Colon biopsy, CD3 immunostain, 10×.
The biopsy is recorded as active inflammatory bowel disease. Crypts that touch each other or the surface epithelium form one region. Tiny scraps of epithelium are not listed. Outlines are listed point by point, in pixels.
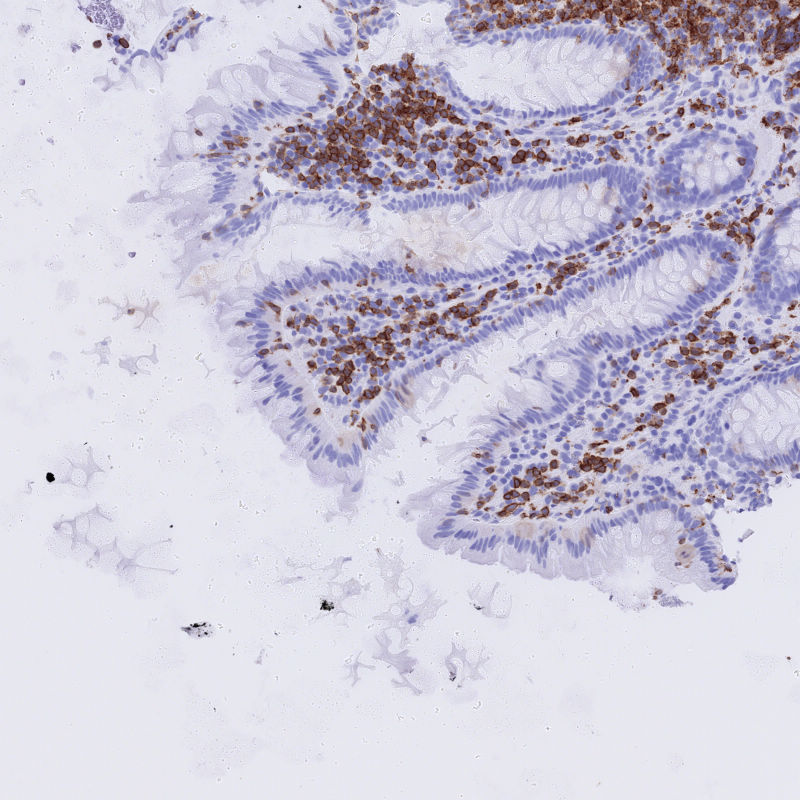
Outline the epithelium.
208,15 205,14 179,29 165,49 160,49 158,45 153,45 149,50 139,49 129,56 129,60 133,62 137,57 139,57 140,64 142,66 144,66 148,62 164,62 167,59 169,53 175,53 178,50 178,46 181,41 189,43 192,49 194,49 195,41 200,36 200,29 206,22 205,18
216,70 206,80 207,89 220,91 227,102 218,103 209,95 197,98 184,114 186,127 171,124 166,146 153,160 166,169 159,177 155,202 174,199 175,185 195,173 184,165 172,169 181,162 198,163 198,170 210,178 180,193 183,204 166,216 175,229 174,239 182,242 182,253 171,261 179,278 175,289 185,285 182,298 200,299 202,306 213,308 219,332 239,358 235,375 250,380 251,407 270,421 287,452 305,461 315,483 341,486 336,499 341,514 358,512 355,503 364,486 366,459 389,455 386,451 395,447 390,435 403,426 404,415 419,421 417,400 427,398 434,376 453,383 465,374 474,376 469,359 483,355 482,347 503,335 514,339 520,328 523,340 555,316 566,324 572,308 579,316 572,317 565,336 558,328 555,338 540,348 545,353 528,353 509,369 520,380 534,381 538,393 507,388 505,402 499,400 473,421 484,427 455,447 457,454 465,453 453,469 457,477 440,477 410,494 399,515 413,521 412,511 423,513 416,532 432,550 442,548 446,555 459,551 470,563 499,562 510,571 528,570 548,580 561,575 588,580 600,591 608,576 624,569 626,555 642,560 649,555 659,577 674,581 683,571 703,591 726,590 735,583 738,574 705,514 663,496 595,516 575,528 548,522 488,525 471,518 501,451 586,399 603,357 665,335 733,287 742,257 730,239 707,232 701,224 559,292 525,299 395,377 349,431 337,432 327,423 306,380 281,355 286,350 281,323 294,301 325,291 480,284 525,266 571,257 626,229 655,200 669,208 710,206 739,192 754,175 758,148 753,134 688,135 664,152 653,183 630,166 606,163 549,175 518,173 462,190 394,196 380,206 407,221 419,218 430,232 426,242 415,247 396,238 371,252 382,241 372,240 367,251 341,248 339,258 323,257 318,265 282,260 270,274 256,269 252,286 241,283 239,272 232,276 232,288 226,273 222,279 215,272 231,252 243,250 261,226 266,234 273,233 272,218 280,205 287,215 276,226 302,224 317,206 328,227 372,231 373,206 338,191 287,191 269,198 259,190 252,195 245,171 252,160 251,147 267,133 336,104 342,93 340,65 358,50 366,53 370,38 375,41 382,30 394,35 399,26 397,2 449,6 444,27 423,29 422,40 408,33 400,61 412,78 431,80 470,110 539,127 613,107 655,80 662,60 643,37 615,26 498,30 491,22 478,23 468,0 318,0 331,17 331,33 323,24 310,24 317,43 301,32 299,43 276,40 278,50 295,53 297,60 262,47 257,53 267,60 266,67 235,63; excluding 494,198 495,201 502,203 499,216 500,219 498,223 502,227 506,235 512,242 512,244 508,245 505,243 499,242 490,235 486,239 486,243 492,245 494,250 492,253 487,252 485,253 490,260 489,264 485,264 476,254 479,250 484,248 479,242 475,241 474,239 479,234 488,230 492,226 492,221 495,217 494,207 492,207 491,211 489,212 481,206 481,203 487,202 492,198; excluding 555,43 559,44 555,62 559,64 561,62 568,61 574,65 575,69 582,71 577,76 570,76 569,71 572,68 567,65 565,66 567,69 566,79 569,80 575,86 575,88 583,99 583,101 579,104 573,101 564,86 565,81 562,80 558,81 556,84 553,84 552,90 548,84 546,77 540,70 540,67 543,64 545,65 548,64 546,57 549,50; excluding 550,105 529,100 523,94 521,85 515,86 513,89 522,101 521,109 511,108 508,97 504,95 498,98 496,93 489,98 486,92 481,99 471,98 453,78 449,67 458,68 447,60 446,56 452,56 462,67 466,64 460,62 459,57 453,54 456,48 464,49 484,45 490,50 490,55 493,57 496,52 505,50 511,55 513,53 510,49 521,41 526,49 523,59 527,62 527,71 529,73 539,72 542,75 535,84 543,92
799,165 799,194 776,212 753,261 747,298 761,313 777,313 799,297
799,365 751,376 715,402 700,434 712,457 745,472 799,472 799,406 795,401 794,412 778,393 799,400; excluding 762,407 765,408 767,413 771,417 771,419 769,421 770,422 777,422 780,427 779,430 770,440 766,440 764,438 765,432 769,428 772,428 768,423 763,422 765,427 759,435 756,431 756,425 758,422 757,416
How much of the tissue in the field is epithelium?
About 50%.